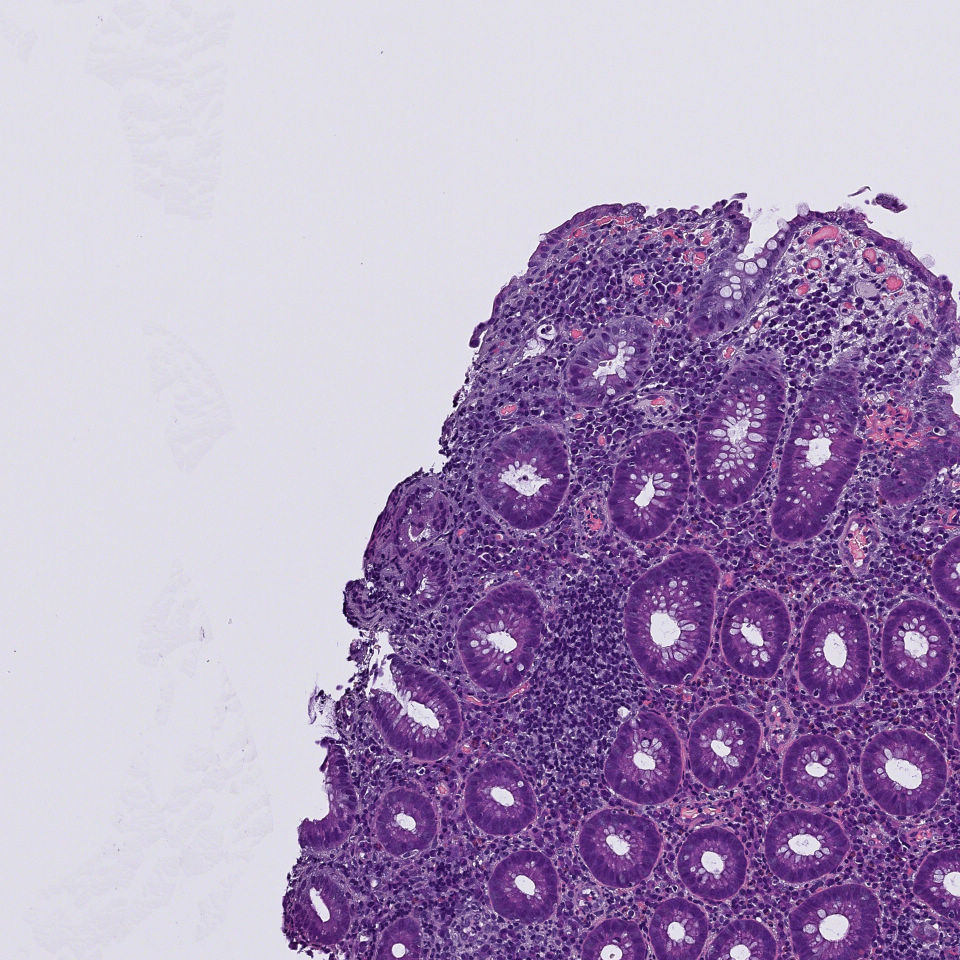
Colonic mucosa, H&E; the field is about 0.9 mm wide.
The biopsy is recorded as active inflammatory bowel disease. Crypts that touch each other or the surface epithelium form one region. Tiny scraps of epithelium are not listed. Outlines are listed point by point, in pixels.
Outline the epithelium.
469,343 471,347 477,347 481,335 501,315 502,305 541,277 545,270 544,264 555,247 589,224 625,218 650,230 664,230 690,222 727,223 731,233 727,247 712,264 692,311 693,330 701,335 723,332 744,319 763,296 777,263 793,238 813,221 823,221 871,243 885,252 895,264 917,278 929,291 932,321 939,335 936,351 919,388 924,413 932,432 906,450 880,477 879,490 882,496 894,504 917,498 942,470 959,465 959,416 953,408 949,380 959,350 959,317 952,294 953,285 946,276 937,276 899,241 872,228 870,225 873,222 859,209 810,210 788,221 753,256 746,257 744,252 750,243 751,224 742,212 742,206 736,202 718,201 700,212 697,205 681,210 673,207 660,208 655,215 649,215 648,208 640,203 603,204 575,214 545,236 530,257 526,273 514,276 502,288 493,302 490,318 475,328
646,324 627,318 605,327 578,350 567,383 577,402 600,407 639,382 650,361 651,332
753,358 725,382 698,430 699,484 711,501 725,507 744,502 755,490 784,419 782,379
847,358 828,370 813,389 785,446 772,525 791,542 809,539 824,528 860,461 858,366; excluding 828,439 830,441 828,446 828,450 830,453 829,457 823,460 819,465 813,464 808,458 811,442 815,439
428,488 417,488 395,514 390,543 402,556 419,551 406,569 403,588 408,604 419,613 435,608 450,586 448,555 435,541 447,524 448,506 441,495
545,426 524,428 504,438 487,453 478,473 477,486 489,507 526,531 550,520 570,480 566,450
669,431 644,436 616,470 609,515 616,527 637,541 665,531 686,498 690,467 683,446
517,584 493,591 465,617 457,634 459,650 475,682 501,695 515,690 529,674 542,631 539,600
700,552 681,553 651,570 633,587 625,607 626,640 633,656 659,682 673,685 695,674 711,642 719,571; excluding 654,614 667,615 678,627 679,635 671,645 663,646 653,639 651,626 652,616
760,589 740,597 730,607 723,622 721,642 725,657 734,669 754,678 767,678 777,670 785,653 790,619 781,600
840,601 822,604 814,611 798,655 802,683 830,706 860,695 870,670 867,625 854,605; excluding 835,634 840,638 846,652 845,661 840,667 832,664 826,658 824,652 825,642 828,636
910,601 894,611 885,625 883,666 898,685 924,691 936,685 948,671 953,641 936,610
956,538 937,556 932,578 940,595 959,608 959,538
332,738 322,742 326,750 321,769 325,774 328,812 320,819 306,820 299,829 299,843 317,851 340,845 349,836 357,811 357,795 346,754
392,657 389,670 401,698 382,689 372,692 369,705 387,742 402,753 424,761 447,755 462,730 455,697 435,675 399,656; excluding 407,705 409,703 417,703 426,709 429,709 434,714 438,722 438,726 433,728 417,721 409,714
491,761 468,780 465,809 486,833 512,834 534,818 536,799 526,778 514,765
643,713 620,729 608,755 605,775 610,785 626,798 656,805 673,796 680,784 681,745 662,718
721,706 707,712 693,726 688,756 691,769 701,782 710,788 728,789 743,780 754,764 761,731 753,718 743,711
799,739 785,754 783,780 788,790 801,801 816,805 838,800 848,785 845,752 826,736
883,732 870,743 862,760 866,790 879,805 903,817 930,809 946,785 944,759 930,740 915,731; excluding 887,763 890,760 907,762 914,766 921,775 919,785 915,788 909,788 893,780 887,772
317,874 295,891 291,916 296,928 310,940 331,945 348,931 351,907 345,892 335,881
408,789 389,793 376,820 379,840 395,855 426,848 437,831 437,815 429,800
522,850 494,871 489,882 490,897 496,910 506,918 538,922 553,912 559,899 559,882 546,857
604,810 584,826 579,836 580,853 596,879 624,888 649,875 661,850 661,837 646,818
707,827 685,842 677,865 689,890 704,899 719,901 731,897 742,886 747,860 743,845 731,832
821,813 790,811 769,826 766,859 779,877 796,884 815,879 844,858 848,841 842,829; excluding 790,841 796,836 809,836 814,838 820,845 819,848 812,854 803,854 796,852 790,846
871,891 847,884 819,893 800,906 790,919 793,948 800,959 858,959 866,952 879,916 879,904; excluding 826,918 830,916 841,916 847,920 848,927 841,938 834,940 828,939 822,934 820,927
932,855 921,867 914,890 936,912 959,923 959,895 951,893 944,882 948,874 959,873 959,848
416,923 410,919 403,919 393,924 383,934 374,959 421,959 422,937
581,959 645,959 646,946 635,925 623,919 610,919 589,934
666,901 650,924 650,939 657,957 697,959 708,937 709,925 705,915 684,899
706,958 774,959 776,942 769,931 759,923 739,920 731,923 716,936
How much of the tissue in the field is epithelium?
About 40%.